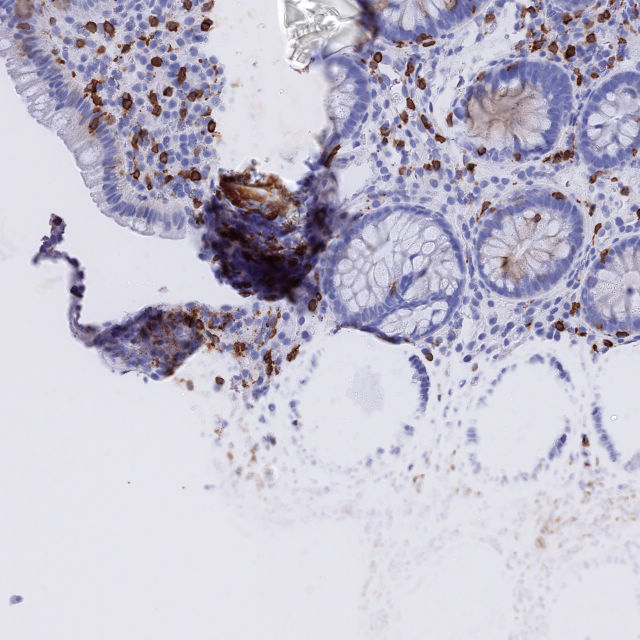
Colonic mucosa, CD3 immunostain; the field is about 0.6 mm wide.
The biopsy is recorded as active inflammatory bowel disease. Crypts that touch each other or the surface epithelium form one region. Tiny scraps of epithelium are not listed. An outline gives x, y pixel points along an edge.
Epithelium:
0,0 0,58 30,117 53,130 72,154 103,215 120,227 160,239 184,239 201,231 206,221 195,209 146,201 130,187 114,119 74,79 51,45 48,20 53,13 94,14 113,0
347,56 331,57 322,66 322,75 329,86 325,113 331,132 324,150 307,161 311,170 321,169 344,149 370,103 366,74
352,0 359,24 373,37 393,44 424,43 462,26 489,1
562,67 522,59 481,73 451,112 451,124 462,129 463,152 496,166 552,152 575,104 574,85
636,71 614,75 588,101 578,126 578,139 584,161 594,169 612,171 625,165 639,149 639,73
421,205 369,212 332,246 322,288 344,328 411,345 444,329 460,308 468,283 464,245 447,218
563,193 530,189 511,198 484,224 474,254 478,273 491,291 507,299 527,299 550,290 566,275 584,243 586,223 580,207
639,234 607,249 584,283 584,318 602,332 639,333
412,356 409,359 409,364 413,370 413,379 417,385 419,408 425,411 430,396 431,379 427,367 421,358
594,402 592,403 591,416 594,422 594,427 599,434 599,442 606,448 609,459 615,462 619,454 615,449 614,443 611,440 610,436 603,427 602,408 600,405 597,405
Epithelium makes up about 35% of the tissue, in 10 regions, 4 cut by the border.